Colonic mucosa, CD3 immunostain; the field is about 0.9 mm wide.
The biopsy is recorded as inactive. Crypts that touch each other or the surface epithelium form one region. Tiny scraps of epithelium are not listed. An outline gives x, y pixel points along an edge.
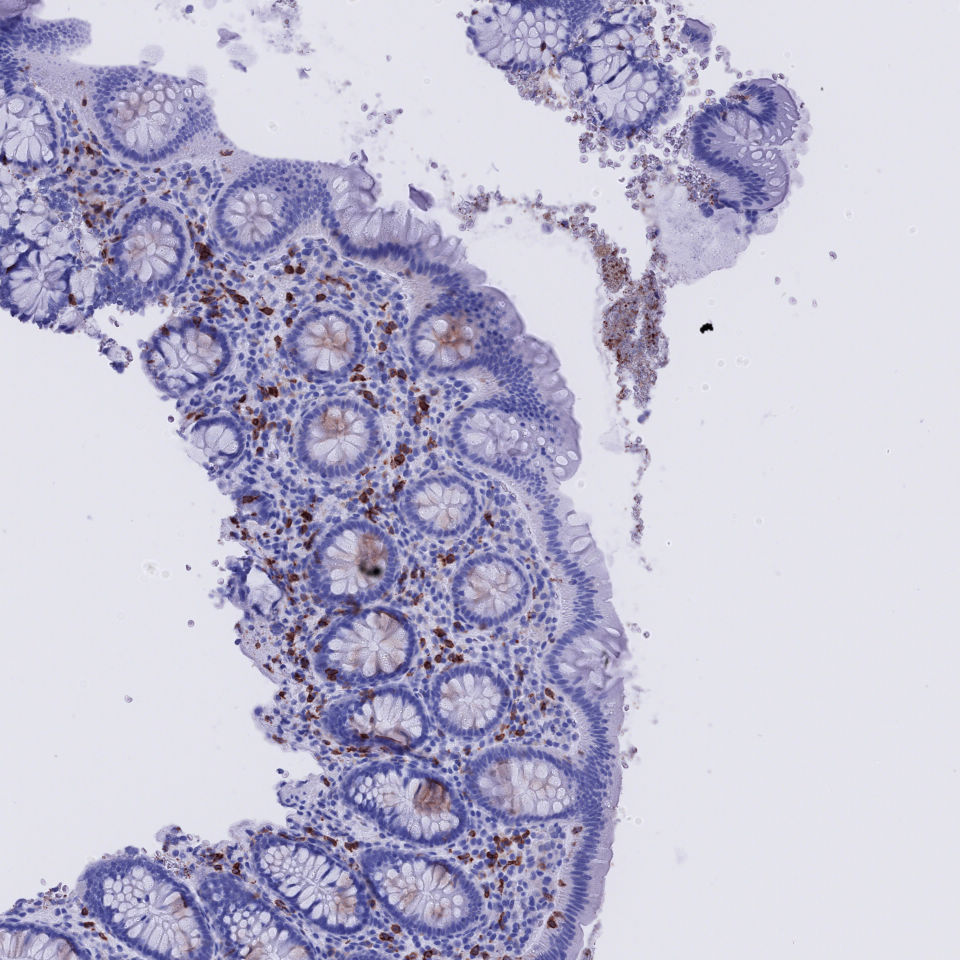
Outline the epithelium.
0,0 5,166 33,176 57,163 61,137 50,99 76,106 108,146 133,163 213,156 227,186 212,225 228,248 262,256 300,234 327,235 345,255 412,287 407,346 422,369 481,385 449,433 463,457 519,494 556,574 562,618 544,667 576,711 581,740 572,757 494,747 470,764 465,784 477,805 505,825 572,826 558,900 522,959 576,959 586,928 602,908 613,861 629,638 611,600 603,553 589,525 573,522 576,512 560,490 579,468 575,396 554,350 526,331 515,304 468,262 458,238 409,210 378,206 378,185 361,164 271,159 241,148 220,128 203,76 143,65 69,66 68,56 91,40 88,22 39,18 43,0
470,18 478,56 519,78 559,80 573,98 589,94 619,143 665,124 684,96 677,71 652,59 629,18 638,0 483,0
683,19 675,31 678,42 698,57 708,56 711,53 711,44 715,35 712,27 695,17
768,78 736,85 727,96 706,105 689,130 689,146 699,169 713,183 721,205 730,211 769,212 780,207 790,193 784,146 800,112 792,93
0,174 0,308 20,323 73,335 97,310 136,313 178,280 188,243 170,209 141,202 106,259 76,205
201,318 172,320 161,327 143,349 141,359 145,372 154,385 171,399 181,399 204,388 225,371 233,360 233,351 225,334
308,312 286,338 291,360 308,379 344,378 359,364 365,349 360,326 337,309
225,413 198,419 187,428 185,438 202,454 202,467 211,479 223,477 235,466 245,450 245,434 241,424 235,417
233,494 236,517 239,520 261,529 267,529 276,524 277,514 265,494 250,486 242,486
336,398 302,418 296,451 311,472 328,480 345,480 370,463 382,444 375,410 353,398
417,480 403,495 402,508 419,531 433,538 454,538 475,523 479,499 468,481 455,475
248,565 235,576 228,598 245,615 264,619 276,612 283,593 277,580 264,566
360,520 331,530 307,568 307,586 319,601 356,607 324,634 314,659 320,676 347,687 394,679 418,651 416,627 386,606 361,608 388,595 401,561 392,537
496,553 476,556 462,566 451,583 453,606 480,631 512,620 525,610 531,597 531,584 523,569
431,724 417,695 395,686 363,691 337,702 323,717 327,733 346,746 398,754 416,750 429,736
342,784 345,804 409,843 453,843 467,828 467,810 451,785 412,764 375,763 353,772
448,667 434,679 431,711 437,722 458,739 487,737 501,723 510,704 507,683 478,664
78,882 89,917 150,959 210,959 214,939 207,912 226,959 317,959 303,935 226,874 201,874 197,889 203,907 181,882 144,857 96,862
252,846 258,878 307,922 334,935 365,929 371,908 364,887 345,863 288,834 267,834
361,862 363,877 382,908 417,934 449,937 474,924 484,909 480,892 464,871 440,858 376,849
0,920 0,959 92,959 72,936 35,923
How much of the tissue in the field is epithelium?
About 55%.